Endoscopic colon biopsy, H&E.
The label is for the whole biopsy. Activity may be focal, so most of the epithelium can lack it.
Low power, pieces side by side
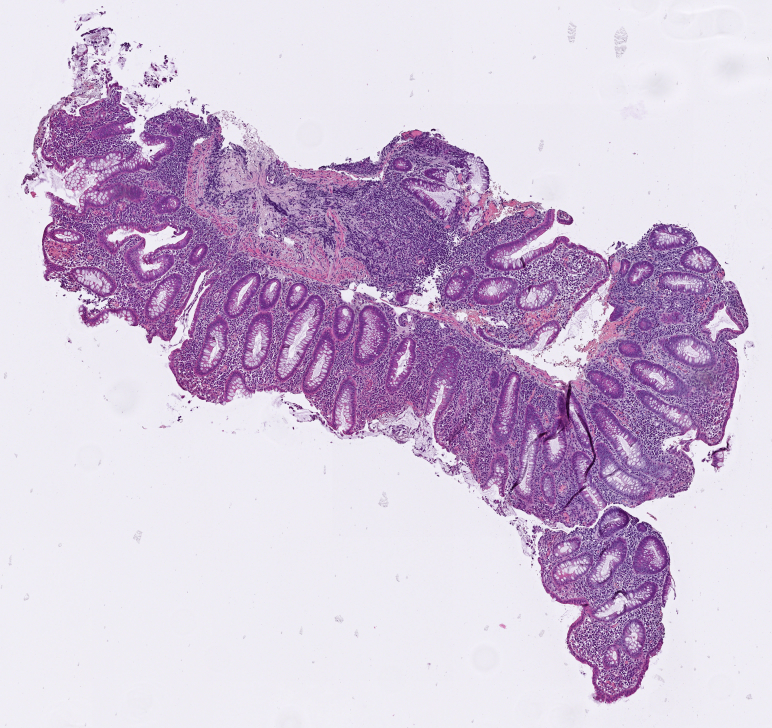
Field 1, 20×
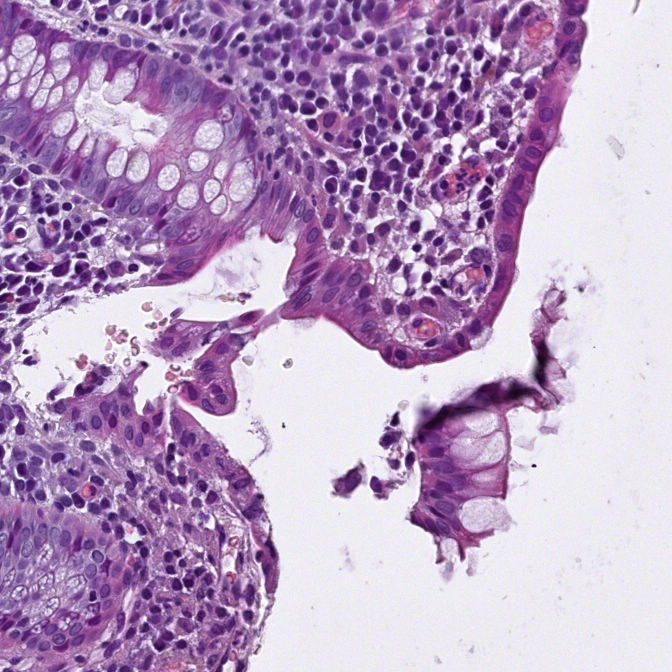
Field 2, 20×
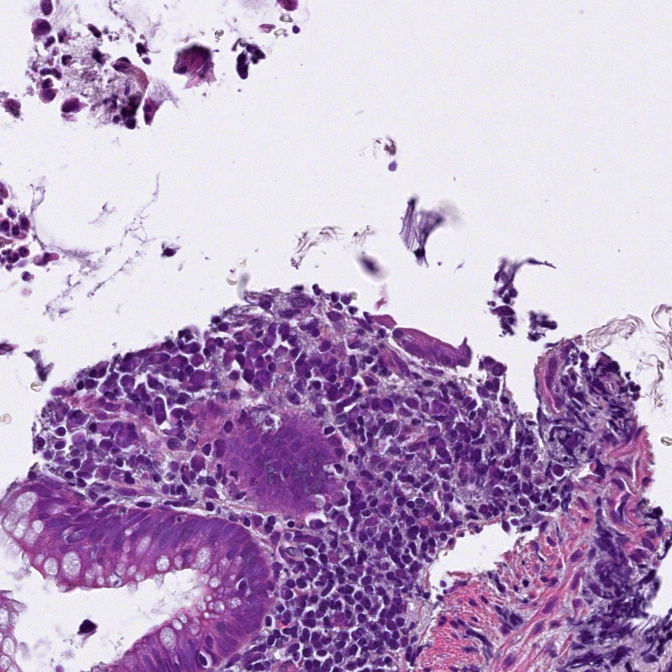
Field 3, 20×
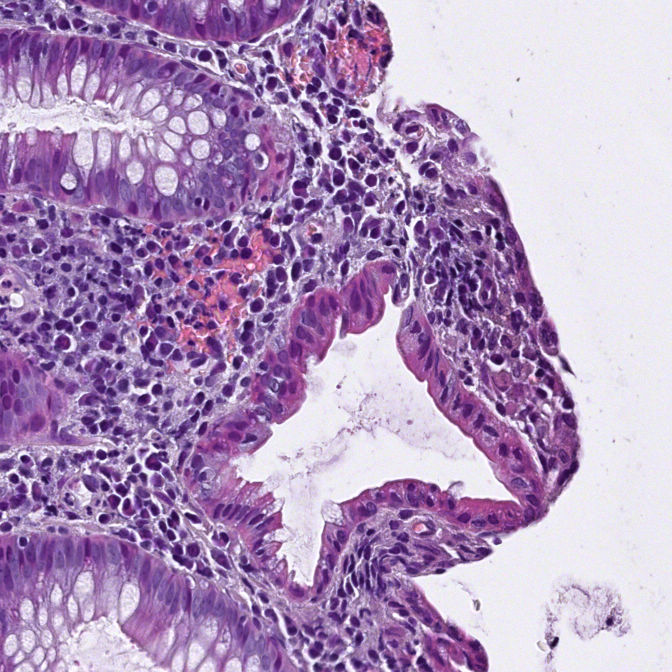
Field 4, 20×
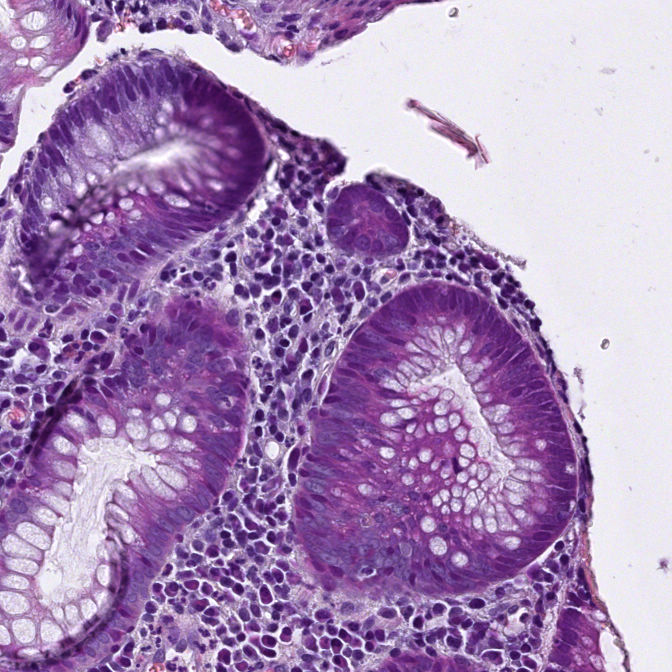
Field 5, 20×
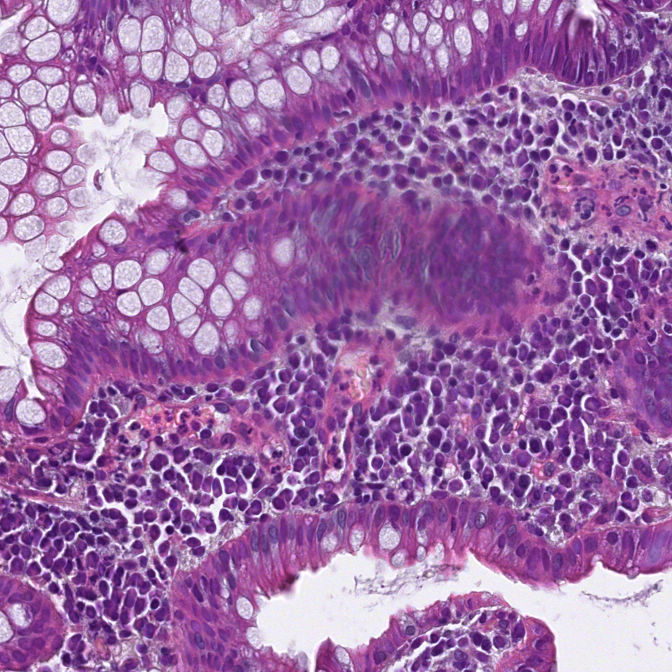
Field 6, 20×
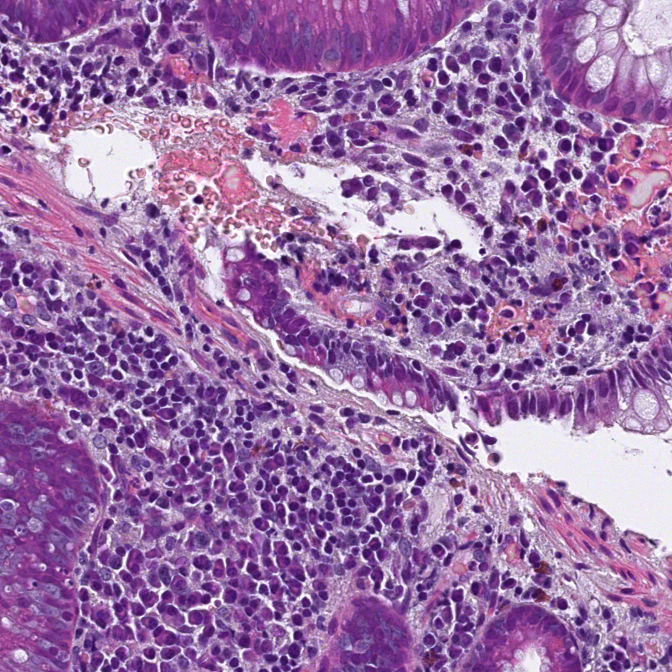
Inflammatory bowel disease, active.